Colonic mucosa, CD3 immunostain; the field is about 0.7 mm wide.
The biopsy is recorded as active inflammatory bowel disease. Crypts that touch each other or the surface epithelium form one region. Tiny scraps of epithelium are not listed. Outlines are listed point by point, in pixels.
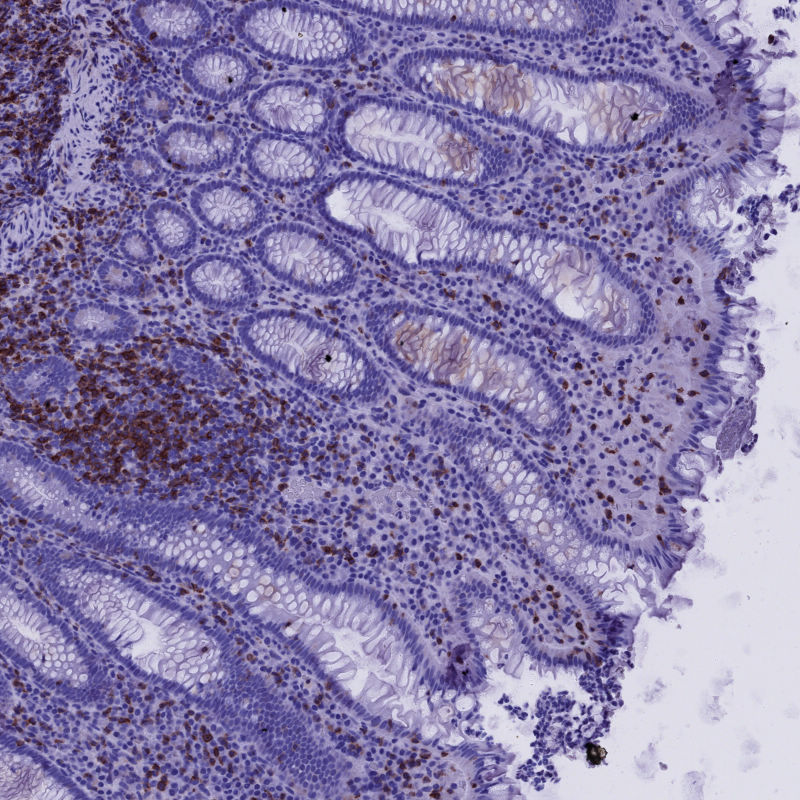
Epithelium makes up about 50% of the tissue, in 22 regions, 6 cut by the border.
Epithelium:
793,53 760,46 749,28 748,0 666,0 688,40 718,68 712,89 633,67 581,71 464,49 415,50 393,67 399,82 419,96 572,154 615,157 701,138 720,143 717,155 673,176 647,204 653,229 699,269 706,329 690,366 688,398 658,467 660,492 645,537 600,529 503,435 446,409 421,409 413,417 518,549 579,607 587,645 544,644 515,604 471,573 447,586 461,642 439,658 387,593 358,580 316,575 268,530 195,503 107,494 33,447 0,441 0,498 29,521 106,558 182,577 296,657 344,711 455,764 467,781 465,799 526,799 509,774 517,755 493,743 486,730 483,700 495,689 493,675 519,681 527,671 539,680 566,676 583,683 626,658 644,615 662,608 660,595 697,560 700,515 685,503 698,500 708,478 752,439 765,368 749,340 761,305 747,289 767,252 756,240 776,235 790,200 747,192 777,179 777,151 799,133 792,112 798,99 767,80
130,11 134,29 145,41 163,49 195,45 213,29 208,9 197,0 140,0
138,94 137,104 140,111 145,115 167,117 176,107 174,99 158,88 146,87
157,137 157,150 162,158 185,174 213,173 231,166 241,145 238,135 228,126 200,126 187,121 172,124
181,66 185,81 212,101 232,103 249,96 247,115 262,131 250,139 245,160 249,171 270,187 293,192 318,183 328,160 310,141 324,137 332,125 348,158 432,186 475,191 520,165 512,148 422,103 366,94 337,115 331,92 307,81 278,80 254,91 258,70 253,62 217,44 195,50
231,27 257,53 290,65 339,66 358,61 369,50 366,37 355,25 328,9 298,1 250,4
320,0 400,25 547,43 597,37 626,14 625,0
190,213 168,201 151,205 143,216 145,228 128,230 120,239 118,252 138,266 153,264 158,251 171,257 187,255 199,242 197,223
125,159 124,172 126,176 139,186 151,185 161,179 163,168 151,153 138,151
184,274 189,292 214,311 234,311 258,296 258,281 240,260 226,255 198,258
191,194 190,204 206,227 228,238 253,233 267,217 261,197 247,186 229,180 200,185
254,240 262,266 278,280 312,296 341,295 355,286 357,269 353,259 318,231 285,221 266,228
315,197 328,223 403,270 444,269 500,281 588,347 625,351 648,347 667,334 660,304 594,241 486,218 441,195 370,172 344,172 324,183
83,372 61,358 39,357 20,366 11,376 9,386 22,399 43,399 74,387
65,316 68,330 90,343 124,343 137,331 137,319 120,303 81,301 73,304
100,267 99,279 106,290 134,299 147,296 151,290 144,276 122,262 110,260
172,357 180,373 195,381 213,385 224,376 222,368 213,359 199,352 181,349
239,323 253,357 312,394 372,407 392,393 387,375 350,336 308,314 266,309
366,312 374,341 409,379 490,405 540,440 559,442 570,434 565,394 523,347 415,302 390,300
0,569 3,654 37,684 70,701 91,705 101,700 109,680 95,654 65,621
30,552 27,567 117,661 254,743 286,784 308,796 330,795 358,771 202,614 82,555 50,545
0,727 0,799 96,799 47,757